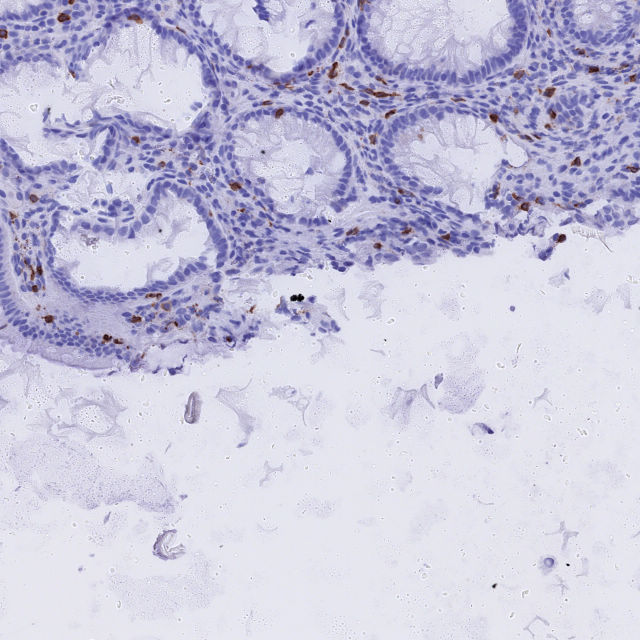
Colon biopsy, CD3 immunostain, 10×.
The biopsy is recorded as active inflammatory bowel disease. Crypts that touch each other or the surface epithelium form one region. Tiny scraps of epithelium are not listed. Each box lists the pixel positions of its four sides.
Epithelium makes up about 45% of the tissue, in 10 regions, 6 cut by the border.
Epithelium:
left=0, top=7, right=223, bottom=179
left=0, top=0, right=60, bottom=23
left=184, top=0, right=345, bottom=87
left=220, top=105, right=357, bottom=229
left=356, top=0, right=529, bottom=87
left=378, top=103, right=514, bottom=221
left=543, top=88, right=596, bottom=132
left=559, top=0, right=639, bottom=47
left=0, top=180, right=229, bottom=390
left=494, top=153, right=533, bottom=175